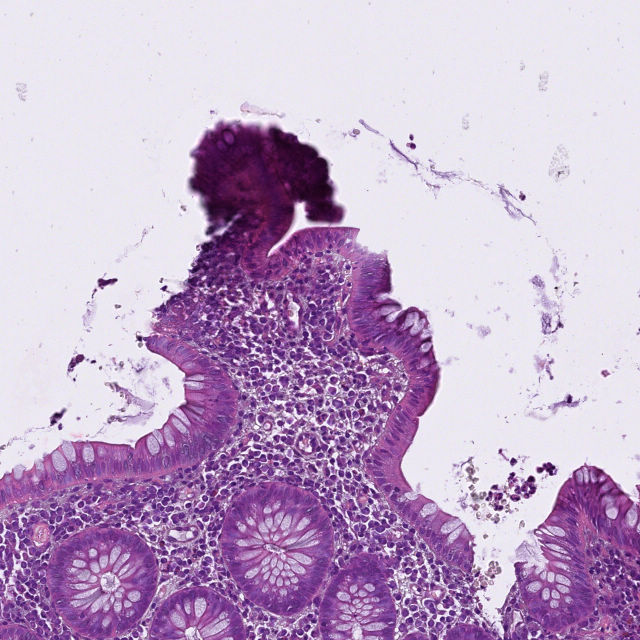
Colonic mucosa, H&E; the field is about 0.6 mm wide.
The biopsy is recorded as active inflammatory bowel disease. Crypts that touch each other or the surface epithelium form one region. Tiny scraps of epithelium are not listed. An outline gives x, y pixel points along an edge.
Epithelium makes up about 40% of the tissue, in 9 regions, 7 cut by the border.
Epithelium:
265,220 242,253 244,266 254,279 262,282 278,279 301,256 322,249 340,252 352,263 349,324 362,346 391,352 407,374 404,396 365,457 365,468 385,499 440,558 461,570 469,570 475,560 474,536 458,517 415,490 402,469 419,419 433,402 441,377 426,314 415,307 403,309 389,296 393,290 392,270 386,251 377,254 358,243 358,228 304,228 271,252 293,220 287,216
232,380 178,337 145,337 147,349 183,373 183,403 160,428 133,444 70,441 30,468 6,473 0,479 0,512 90,479 149,477 204,460 222,447 235,422 239,404
268,482 231,506 220,547 241,590 264,609 287,617 303,611 319,590 335,537 316,498
595,466 584,465 572,474 537,529 544,565 529,565 525,560 514,565 525,607 552,631 578,623 594,609 596,592 587,556 587,532 595,530 639,554 639,486 634,501
0,628 0,639 44,639 23,626 9,625
93,528 56,550 49,586 54,605 71,627 104,639 131,629 144,615 158,586 159,568 151,548 134,532
149,630 149,639 246,639 242,619 233,604 205,588 172,595 157,611
376,556 365,553 354,557 332,580 320,607 322,639 394,639 398,614 389,590 391,572
444,639 494,639 483,629 468,624 458,625